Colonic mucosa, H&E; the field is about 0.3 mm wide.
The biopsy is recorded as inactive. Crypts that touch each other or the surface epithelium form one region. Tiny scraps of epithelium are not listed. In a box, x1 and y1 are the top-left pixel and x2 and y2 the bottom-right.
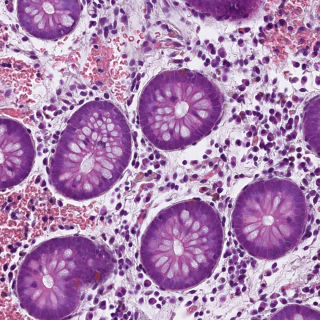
Epithelium makes up about 35% of the tissue, in 10 regions, 6 cut by the border.
Epithelium:
x1=0 y1=117 x2=36 y2=192
x1=17 y1=0 x2=82 y2=41
x1=50 y1=100 x2=133 y2=202
x1=138 y1=69 x2=224 y2=152
x1=185 y1=0 x2=262 y2=22
x1=303 y1=97 x2=319 y2=155
x1=16 y1=235 x2=115 y2=319
x1=140 y1=199 x2=225 y2=292
x1=231 y1=179 x2=309 y2=261
x1=271 y1=305 x2=319 y2=319